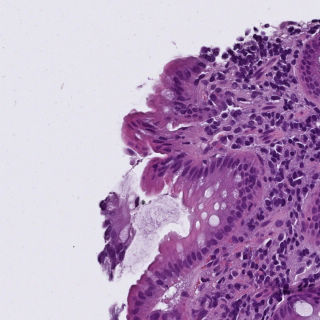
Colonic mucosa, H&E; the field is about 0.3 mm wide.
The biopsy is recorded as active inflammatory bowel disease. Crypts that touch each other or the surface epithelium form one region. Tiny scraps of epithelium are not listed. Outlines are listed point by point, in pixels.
Epithelium makes up about 40% of the tissue, in 5 regions, 4 cut by the border.
Epithelium:
205,51 172,61 146,101 148,109 135,111 124,121 126,143 149,159 140,177 142,190 148,196 166,191 179,199 189,223 185,235 172,232 161,242 153,262 132,286 127,319 191,319 187,302 172,303 167,293 193,275 230,238 265,190 266,169 256,155 210,153 193,144 193,124 233,100 225,92 196,84 211,60
319,34 304,47 297,68 302,88 319,103
116,192 113,192 100,204 100,210 104,217 103,228 106,245 97,256 97,261 107,271 108,277 111,280 114,278 116,268 123,263 136,234 132,202 130,199
319,185 307,200 299,223 305,240 319,249
319,285 308,287 291,296 269,319 319,319